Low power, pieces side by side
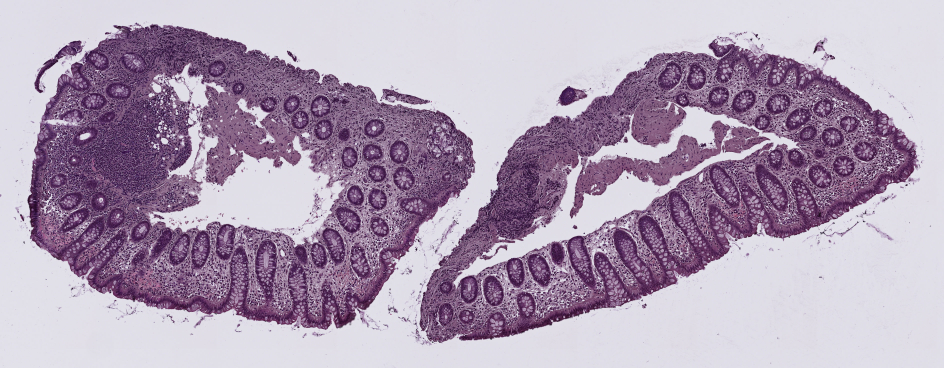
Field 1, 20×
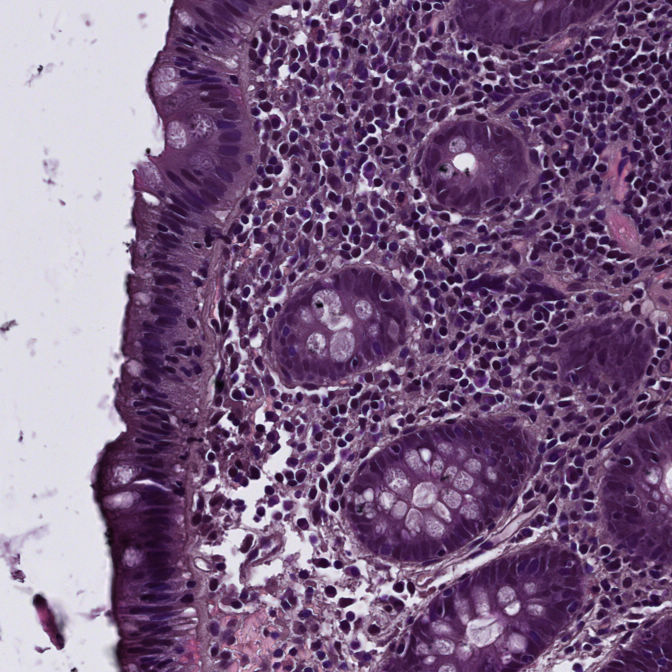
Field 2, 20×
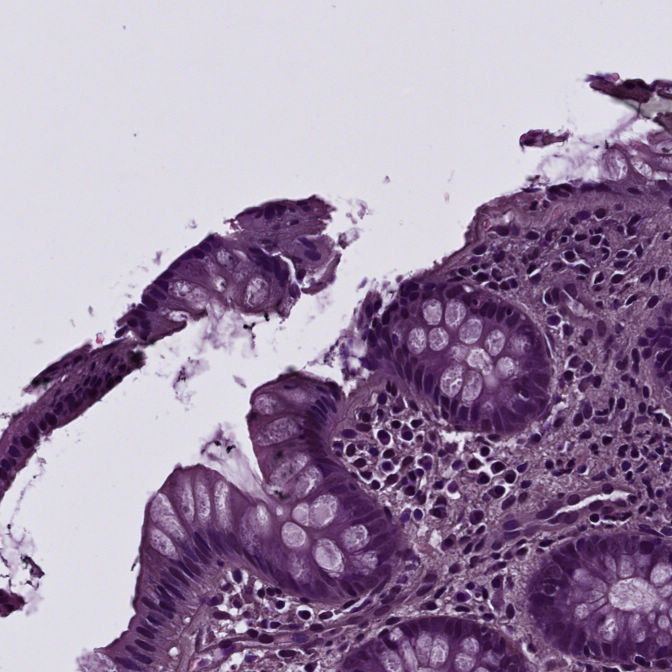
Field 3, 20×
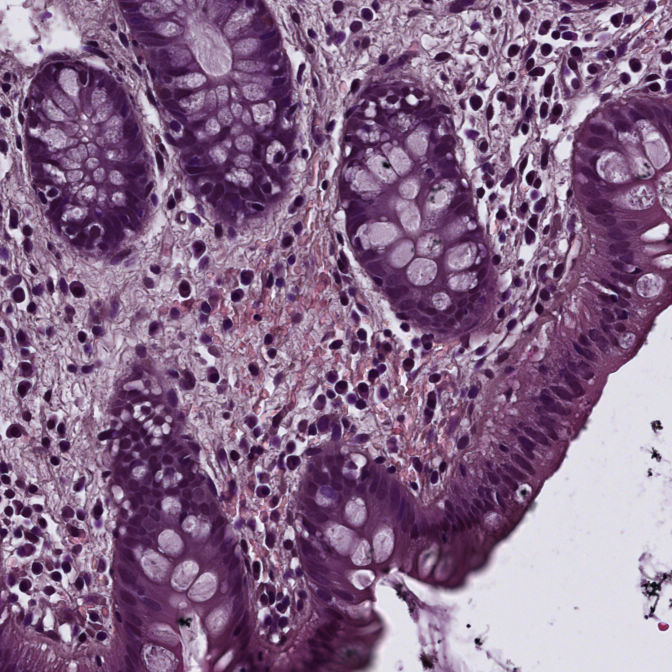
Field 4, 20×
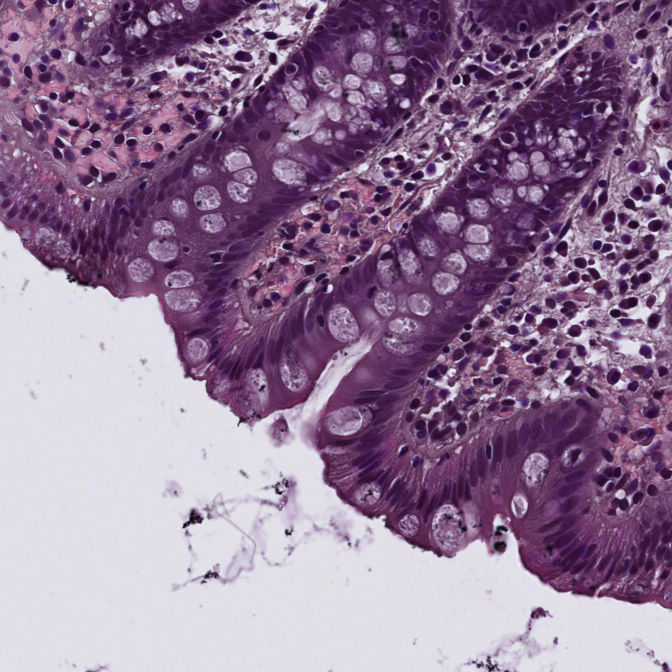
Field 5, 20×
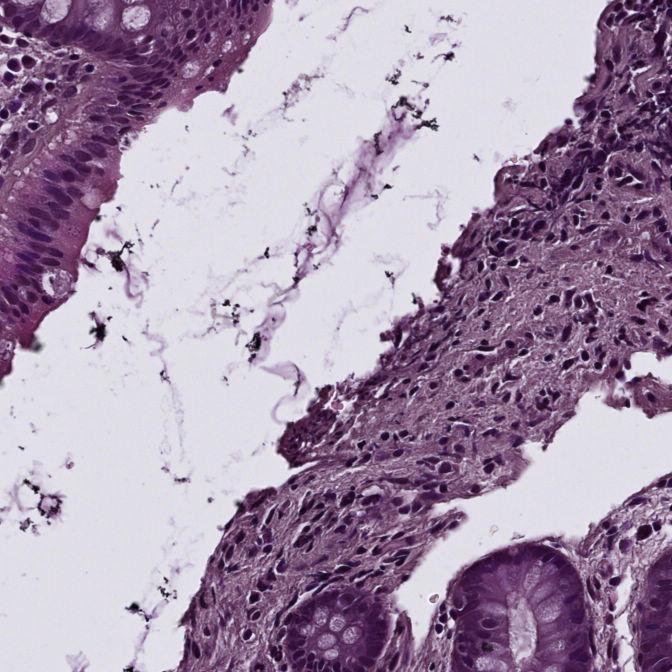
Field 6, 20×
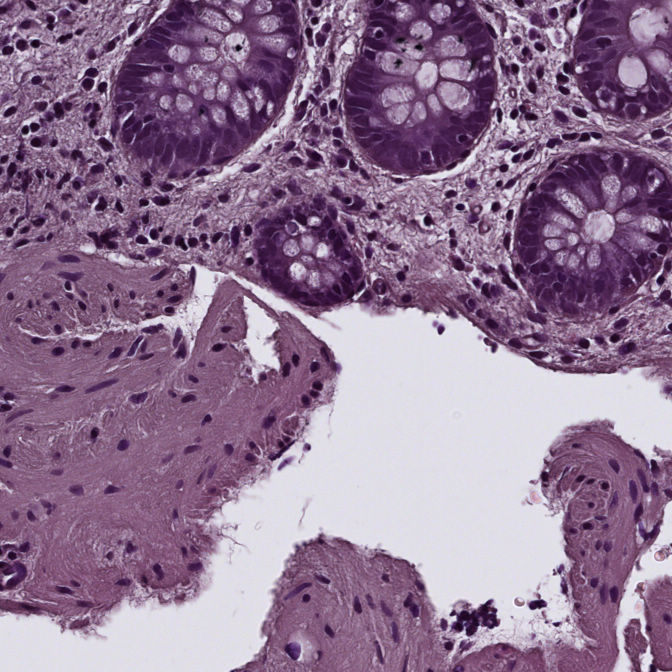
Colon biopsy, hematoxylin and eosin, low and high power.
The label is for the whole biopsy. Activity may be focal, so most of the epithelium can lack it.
Colonic mucosa without active inflammation.